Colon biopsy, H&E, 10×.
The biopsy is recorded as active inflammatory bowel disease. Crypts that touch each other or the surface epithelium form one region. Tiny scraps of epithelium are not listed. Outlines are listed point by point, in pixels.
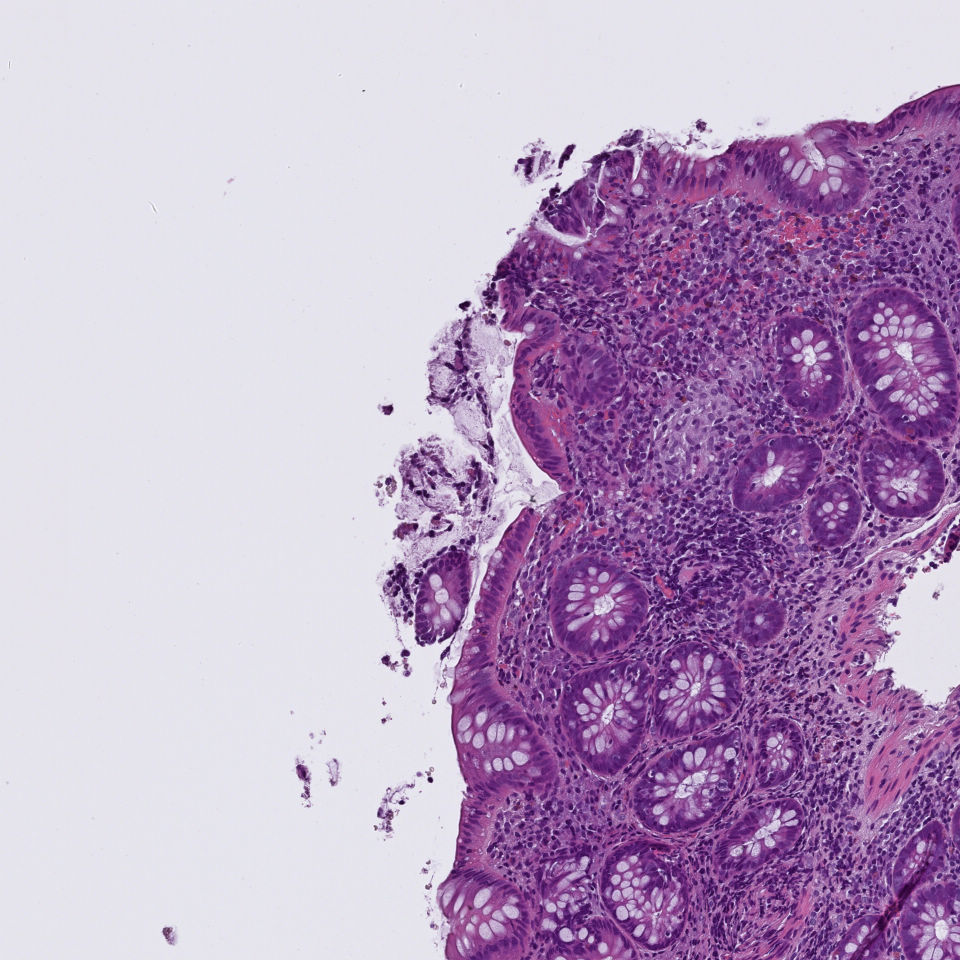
Epithelium:
959,84 901,105 876,122 825,121 802,136 738,140 723,153 709,158 680,152 666,141 646,141 642,130 637,129 618,140 623,150 604,150 593,156 584,176 566,190 557,185 550,190 540,206 544,218 559,233 576,241 568,243 543,231 529,230 500,263 496,277 501,323 521,337 513,363 508,408 530,457 560,490 553,500 555,505 574,497 575,481 547,410 532,390 533,367 553,344 559,328 552,316 528,305 527,292 544,277 563,277 602,289 608,284 616,257 630,233 643,227 663,199 701,199 744,192 772,206 811,217 852,210 869,183 861,159 863,148 902,133 920,131 945,134 959,143
567,334 560,342 564,390 585,407 611,402 621,380 616,362 593,338 580,332
783,318 774,341 777,384 792,408 811,418 825,419 844,399 845,367 840,346 818,320
873,292 855,309 847,334 863,391 894,432 941,438 954,430 959,414 957,365 944,328 910,292
527,506 487,557 453,671 451,734 466,791 454,862 436,897 449,925 445,957 518,959 537,939 549,945 539,959 640,959 636,945 654,952 669,948 690,916 693,890 677,846 646,839 619,846 600,871 599,894 608,915 588,917 594,897 591,852 547,859 526,890 485,858 490,826 506,796 546,793 558,774 550,749 495,680 498,623 540,521 539,511
816,444 782,436 754,447 737,469 732,484 735,504 747,512 768,513 799,499 823,462
846,482 836,481 820,487 807,509 815,539 828,548 846,543 856,531 862,514 859,497
871,443 861,461 862,483 872,503 892,517 909,519 928,515 937,506 946,486 936,453 895,438
460,549 444,554 418,583 415,630 430,645 442,643 456,634 467,615 474,575 473,557
589,554 558,573 551,590 554,633 564,646 595,657 631,639 644,621 648,597 642,585 617,563
779,602 757,598 743,603 733,627 737,638 755,647 776,637 785,623 785,611
732,661 714,647 688,642 672,649 655,673 630,661 595,667 565,690 561,724 592,770 613,775 639,748 651,719 662,740 691,736 728,719 742,696
743,735 730,729 653,762 632,792 636,816 666,836 708,823 736,790 744,758
785,718 774,718 759,731 755,774 764,789 787,782 805,753 806,743 800,729
800,805 783,798 750,808 718,842 713,855 715,874 723,881 735,882 783,855 804,826 805,815
930,821 909,841 894,866 894,893 907,898 900,937 908,959 959,959 959,887 953,883 926,886 944,866 948,848 941,823
886,921 879,915 869,915 858,920 836,944 831,959 881,959 888,940
Epithelium makes up about 40% of the tissue, in 17 regions, 5 cut by the border.